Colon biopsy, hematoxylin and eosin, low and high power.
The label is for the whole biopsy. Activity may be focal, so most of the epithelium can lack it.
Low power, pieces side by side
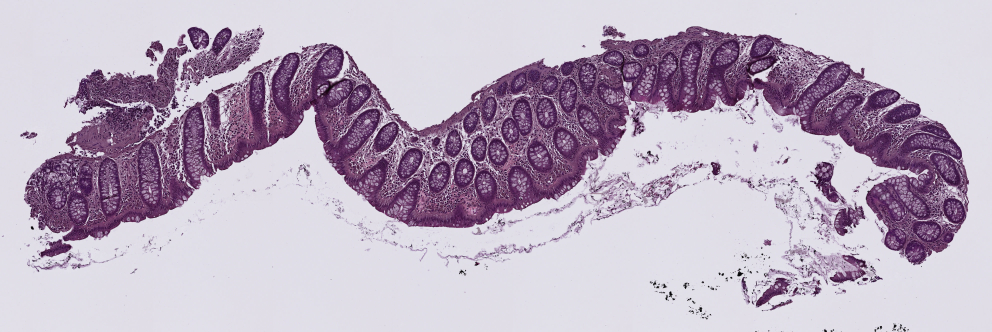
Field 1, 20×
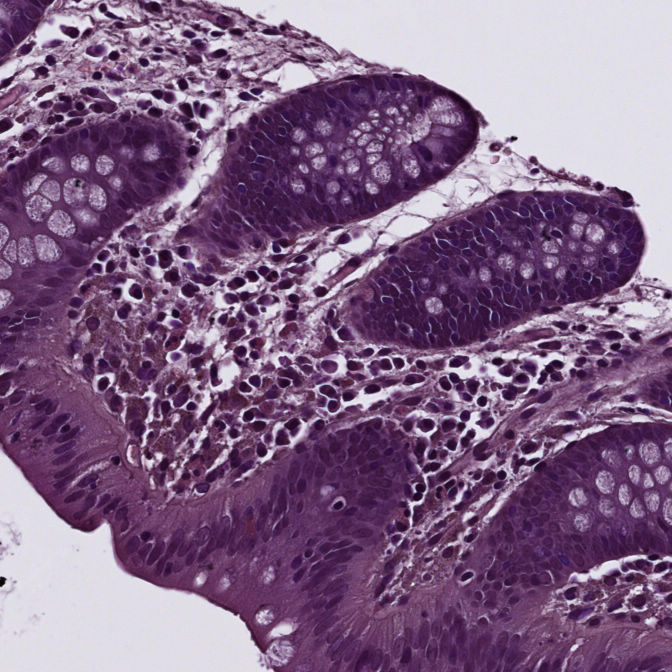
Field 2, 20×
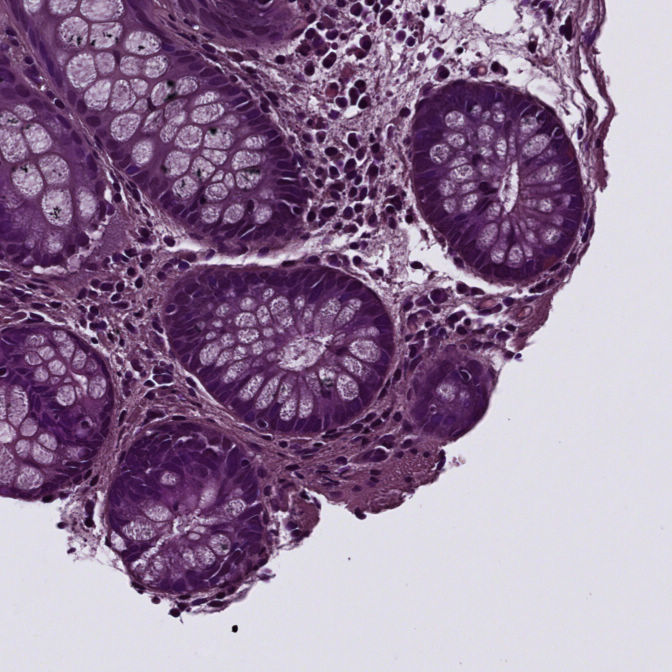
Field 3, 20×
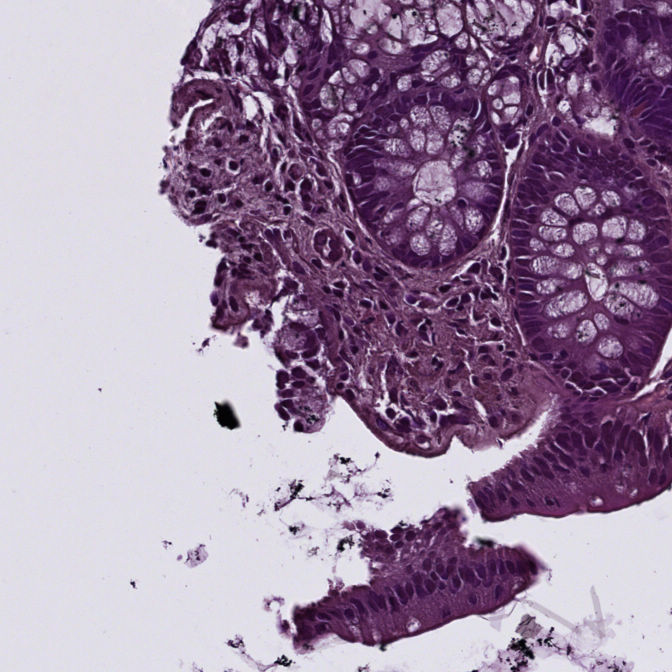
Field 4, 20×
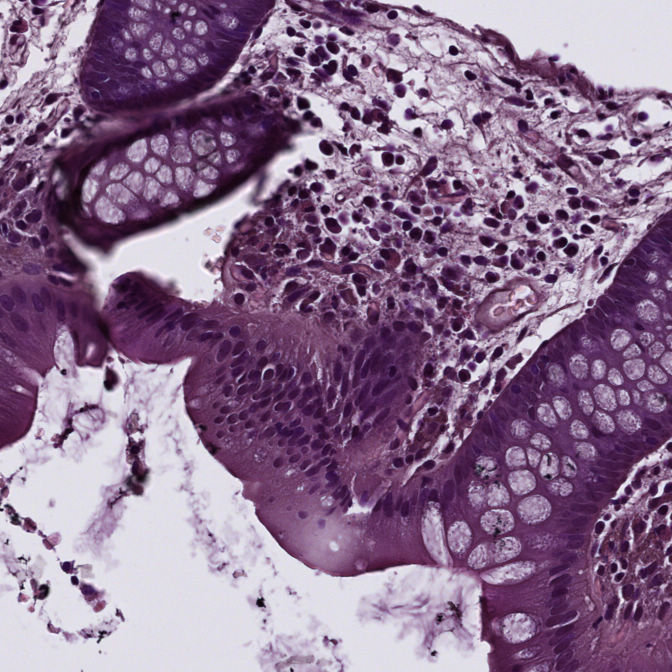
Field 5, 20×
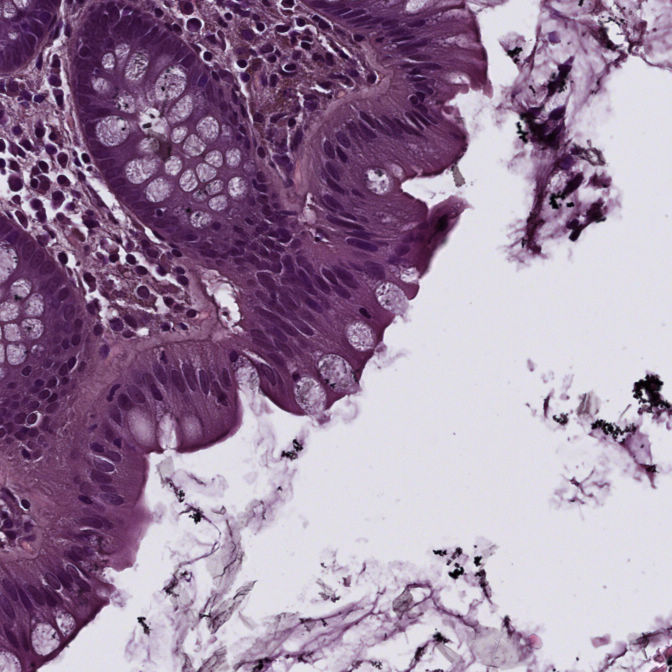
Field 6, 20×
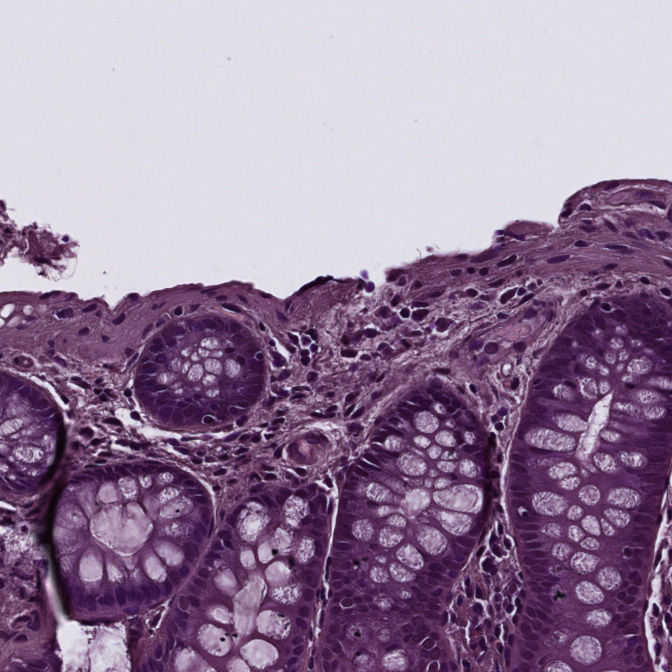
Inactive: the epithelium is free of neutrophils.